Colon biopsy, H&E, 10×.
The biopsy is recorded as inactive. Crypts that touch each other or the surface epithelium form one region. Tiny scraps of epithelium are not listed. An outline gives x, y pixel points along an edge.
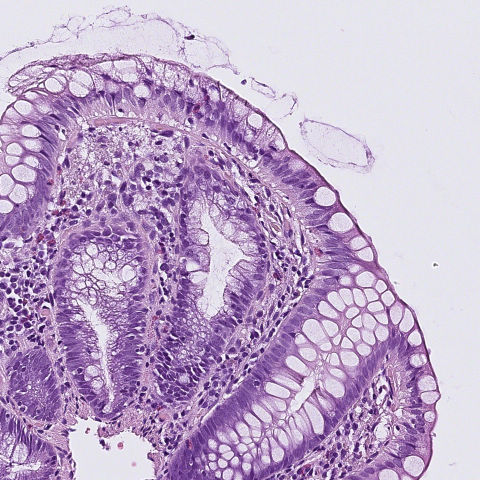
Epithelium:
9,78 15,99 0,120 8,129 0,133 0,234 21,238 42,220 58,156 80,122 127,120 235,156 287,197 316,243 315,286 236,392 185,441 168,479 266,479 315,450 386,366 398,376 401,414 383,454 340,479 425,474 438,413 424,396 439,388 417,315 339,193 278,144 281,131 263,112 185,63 143,53 64,54; excluding 375,321 375,327 372,331 374,341 370,343 361,338 357,341 353,341 348,348 343,348 339,344 334,344 330,351 337,357 338,362 336,364 332,364 329,361 324,362 324,370 321,373 322,377 320,382 314,387 301,406 294,412 291,412 291,402 295,399 298,392 284,381 290,380 299,385 303,383 305,376 292,368 287,363 287,359 289,357 294,357 310,371 314,371 314,363 307,359 301,351 303,349 310,349 318,357 322,357 325,354 325,351 320,345 313,341 304,330 305,323 309,320 313,320 319,324 328,321 335,325 339,325 347,318 348,312 351,309 356,309 360,315 368,314
98,228 74,233 64,245 53,294 67,369 84,403 112,422 143,378 150,251 138,235; excluding 80,301 89,305 95,310 101,322 107,326 110,337 106,342 106,352 104,354 98,345 98,336 92,324 86,318 85,312 79,304
204,161 189,168 182,185 182,263 156,354 160,399 174,410 187,406 261,297 271,265 247,195; excluding 204,213 208,215 213,225 245,256 229,274 231,281 223,289 223,305 209,319 199,307 199,300 204,296 204,288 198,282 193,281 196,273 205,274 210,270 210,247 208,243 202,241 202,236 206,233 201,218
19,353 7,364 9,391 36,420 51,421 60,410 62,397 52,364 41,351
0,405 0,479 52,479 59,464 53,445
Epithelium makes up about 60% of the tissue, in 5 regions, 2 cut by the border.